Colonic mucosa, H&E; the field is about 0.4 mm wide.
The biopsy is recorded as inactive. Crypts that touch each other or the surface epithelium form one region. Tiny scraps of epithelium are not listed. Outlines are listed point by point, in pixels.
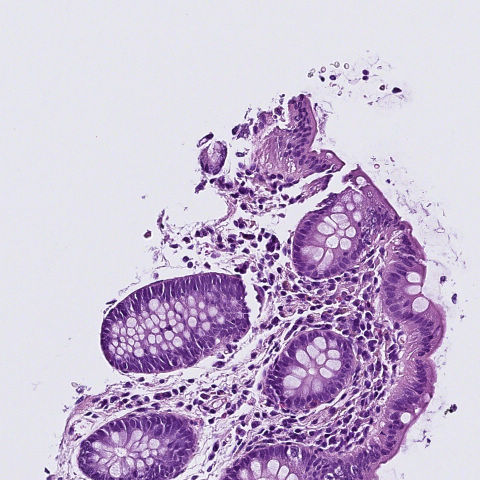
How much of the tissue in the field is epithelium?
About 50%.
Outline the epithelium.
300,96 287,104 288,122 285,126 275,127 253,147 251,155 260,168 281,174 288,180 301,180 316,174 310,183 302,187 305,190 300,194 305,199 326,189 333,174 339,172 343,165 332,151 312,147 317,140 319,126 309,100
223,141 217,141 200,150 198,160 203,172 214,175 221,169 227,154 227,146
361,170 344,176 345,187 302,219 294,233 292,261 304,276 322,280 349,270 375,240 387,246 380,298 386,313 406,331 404,369 379,426 365,444 345,456 296,445 258,447 220,479 378,479 377,470 398,453 433,396 437,368 432,355 442,343 446,318 423,292 427,259 411,226
243,281 225,273 202,272 140,288 103,321 104,357 128,375 157,375 193,366 247,333 250,308
338,333 315,329 297,336 266,373 265,394 299,412 332,401 355,369 352,346
199,441 180,415 130,414 90,435 77,463 90,479 172,479 188,466